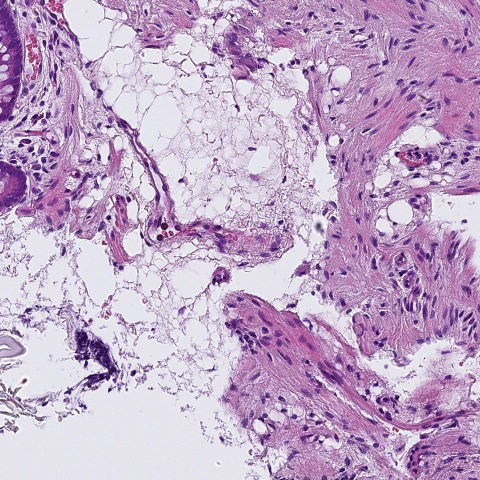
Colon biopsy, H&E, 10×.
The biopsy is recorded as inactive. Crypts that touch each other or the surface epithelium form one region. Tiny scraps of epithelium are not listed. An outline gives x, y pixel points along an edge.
Epithelium:
7,0 0,0 0,125 17,106 25,65 21,35
0,160 1,213 20,202 26,193 28,181 19,168
Epithelium makes up under 5% of the tissue, in 2 regions, 2 cut by the border.